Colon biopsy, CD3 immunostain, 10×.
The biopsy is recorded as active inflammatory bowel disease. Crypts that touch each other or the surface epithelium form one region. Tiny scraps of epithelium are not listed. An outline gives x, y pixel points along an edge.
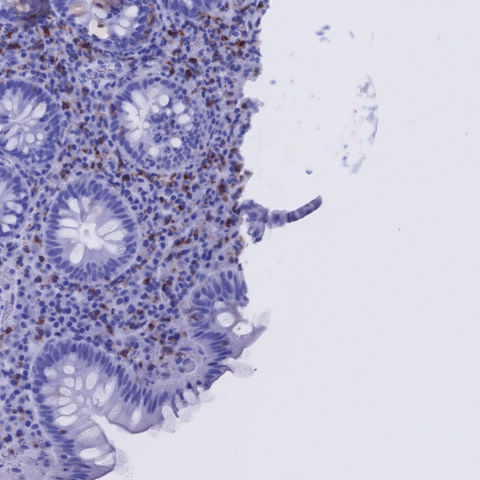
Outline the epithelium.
0,81 0,150 26,164 50,164 64,130 56,102 32,83
0,18 10,21 28,21 39,17 46,9 47,0 0,0
53,0 83,41 113,49 144,43 156,24 152,0
134,81 111,105 112,135 144,167 181,167 199,152 210,122 197,100 175,81 159,76
161,0 164,8 167,11 182,15 188,18 199,18 201,16 206,15 211,11 218,0
0,165 0,241 13,236 25,222 29,208 29,193 12,170
79,179 62,188 52,204 45,252 73,280 105,281 135,254 136,223 114,191 93,179
323,201 316,197 305,203 303,208 270,210 254,200 249,200 242,207 247,218 247,232 252,238 261,239 267,229 282,228 309,216 322,206
239,273 218,273 193,293 185,313 201,364 183,380 153,383 83,343 53,343 38,355 34,402 57,456 48,479 100,479 114,468 116,448 97,417 131,434 160,428 201,404 212,386 235,370 234,362 258,336 255,329 241,332 249,297
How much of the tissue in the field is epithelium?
About 40%.